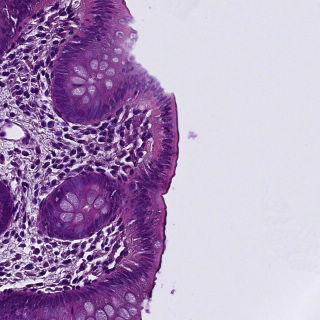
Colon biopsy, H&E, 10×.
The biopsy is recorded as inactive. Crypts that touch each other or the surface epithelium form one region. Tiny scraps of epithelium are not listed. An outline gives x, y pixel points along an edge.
Epithelium:
126,0 73,0 81,19 51,70 50,92 58,114 80,125 122,106 142,117 146,154 124,184 96,172 68,178 40,207 38,226 50,237 76,241 120,215 128,255 110,273 75,289 0,291 0,319 143,319 166,247 165,195 178,164 175,98 130,54
61,0 0,0 0,61 24,26 38,12
1,180 0,180 0,237 10,226 15,213 15,202 9,188
Epithelium makes up about 55% of the tissue, in 3 regions, 3 cut by the border.